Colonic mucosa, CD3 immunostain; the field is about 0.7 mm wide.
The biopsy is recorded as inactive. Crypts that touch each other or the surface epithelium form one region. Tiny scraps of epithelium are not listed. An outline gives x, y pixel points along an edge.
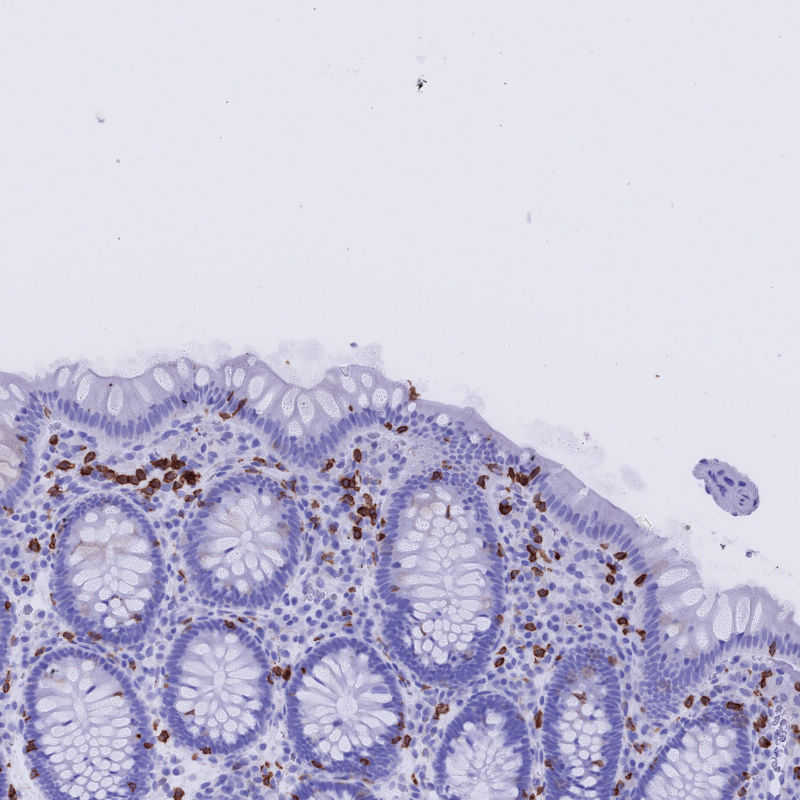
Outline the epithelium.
(0, 370) (0, 519) (28, 496) (41, 442) (56, 422) (126, 445) (202, 413) (252, 431) (304, 472) (322, 469) (364, 432) (398, 436) (416, 465) (386, 502) (373, 584) (390, 656) (426, 685) (469, 685) (499, 645) (507, 565) (493, 490) (505, 480) (564, 531) (608, 551) (633, 580) (637, 693) (648, 722) (677, 715) (727, 659) (766, 656) (799, 667) (796, 613) (769, 590) (743, 584) (708, 593) (694, 561) (562, 464) (517, 444) (476, 409) (423, 398) (371, 366) (334, 367) (311, 387) (249, 352) (216, 366) (184, 357) (128, 374) (78, 362) (33, 377)
(96, 494) (57, 530) (49, 596) (76, 633) (129, 646) (147, 636) (159, 614) (166, 559) (148, 518) (118, 495)
(246, 469) (211, 485) (181, 548) (204, 597) (228, 608) (268, 609) (295, 578) (303, 522) (289, 482)
(0, 584) (0, 683) (9, 662) (13, 630) (16, 624) (15, 609) (7, 592)
(210, 619) (189, 625) (174, 642) (165, 665) (161, 714) (178, 747) (229, 755) (266, 734) (273, 713) (272, 665) (249, 632) (227, 620)
(336, 638) (296, 668) (286, 692) (288, 735) (297, 753) (321, 770) (368, 782) (388, 779) (401, 761) (402, 693) (370, 646) (355, 637)
(0, 749) (0, 799) (14, 799) (12, 796) (12, 782) (6, 766) (6, 760)
(45, 656) (23, 692) (25, 762) (47, 799) (145, 799) (156, 738) (130, 678) (80, 648)
(506, 698) (474, 701) (447, 727) (433, 764) (441, 799) (527, 799) (534, 748) (525, 719)
(596, 644) (562, 655) (546, 688) (541, 719) (546, 799) (610, 799) (624, 741) (623, 692) (616, 662)
(744, 706) (726, 702) (686, 720) (660, 749) (631, 799) (734, 799) (752, 760) (750, 717)
(291, 799) (379, 799) (357, 785) (319, 780) (302, 784)
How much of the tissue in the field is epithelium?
About 60%.